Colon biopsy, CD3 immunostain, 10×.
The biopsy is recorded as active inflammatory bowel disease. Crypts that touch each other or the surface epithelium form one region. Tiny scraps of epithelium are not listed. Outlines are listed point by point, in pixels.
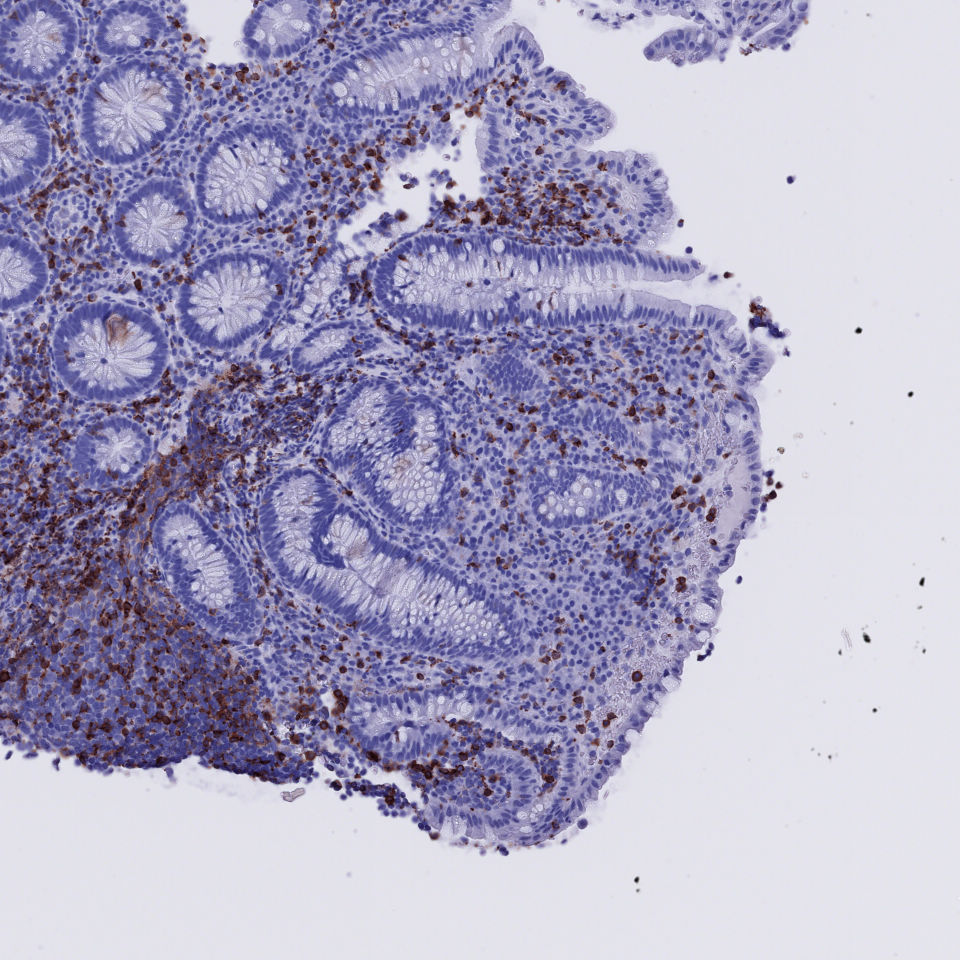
Epithelium:
18,102 0,101 0,199 33,183 50,155 43,117
24,2 0,26 0,67 27,82 51,81 74,54 77,24 56,0
169,66 133,59 105,70 89,85 81,105 81,136 93,153 111,164 129,164 167,139 184,107 184,87
155,7 126,1 109,8 99,21 95,36 100,51 121,56 155,45 165,26
294,135 281,125 261,122 224,132 199,162 196,202 170,180 153,180 132,193 114,214 114,236 123,254 142,266 171,262 197,233 199,209 222,224 271,214 293,196 303,179
244,28 244,42 259,60 290,57 317,36 324,2 259,0
465,0 455,16 400,32 339,63 314,99 321,118 338,123 387,117 436,103 463,109 480,123 475,131 476,156 481,170 489,172 503,161 504,129 485,84 501,67 520,60 575,118 575,125 562,132 570,163 577,169 607,174 629,189 634,205 631,229 623,249 536,247 508,232 473,232 455,239 416,237 380,261 374,285 381,305 399,321 464,333 507,325 551,329 617,322 709,335 737,364 721,406 720,426 743,445 750,463 748,507 681,617 681,642 670,666 647,685 618,730 613,747 581,784 580,747 568,730 533,719 477,686 445,683 349,698 342,715 365,765 408,770 428,757 449,755 459,732 480,725 524,740 542,757 544,782 523,759 490,754 482,762 508,777 511,801 489,812 435,804 427,811 426,822 438,832 447,830 470,840 497,839 527,846 559,833 596,802 602,788 620,771 634,737 642,734 661,707 685,661 716,633 725,593 719,579 759,513 767,474 761,457 756,392 775,358 757,333 762,330 769,340 778,333 764,319 751,319 743,329 725,309 693,305 632,286 635,282 690,282 707,270 698,259 656,250 675,217 666,175 644,153 590,151 615,128 612,112 587,96 583,84 545,64 543,50 528,28 513,22 499,27 512,0
608,0 617,4 629,3 647,16 660,14 693,19 694,25 671,29 643,50 649,61 670,59 681,65 701,63 726,54 736,38 760,49 780,49 787,53 795,35 809,21 812,1
0,234 0,310 12,310 31,302 43,290 47,267 31,244
361,256 330,236 310,260 295,301 273,327 271,321 290,287 286,263 250,251 216,256 186,277 177,305 180,326 190,341 214,350 240,347 260,335 262,359 282,361 298,374 312,375 377,345 370,330 351,320 311,324 333,303 358,295 356,267
63,319 53,340 54,362 66,385 89,400 134,398 158,380 167,364 163,331 140,310 99,302
365,377 324,428 323,455 393,523 420,532 449,531 458,474 445,413 438,402 410,395 394,381
481,362 481,373 501,395 527,400 544,388 544,381 534,368 512,353 495,353
147,432 124,417 94,423 75,443 73,466 88,485 107,485 132,477 151,459 152,440
158,507 151,515 151,550 160,557 184,605 222,634 246,636 254,632 261,613 246,570 230,545 194,506 179,503
266,488 257,525 273,566 300,595 355,629 441,659 488,663 522,659 533,649 535,635 520,610 383,538 315,470 286,470
687,440 671,427 623,419 609,404 590,401 578,405 570,423 623,453 649,458 652,469 614,473 547,466 529,479 532,512 549,529 579,529 612,514 660,502 685,471
Epithelium makes up about 40% of the tissue, in 17 regions, 7 cut by the border.